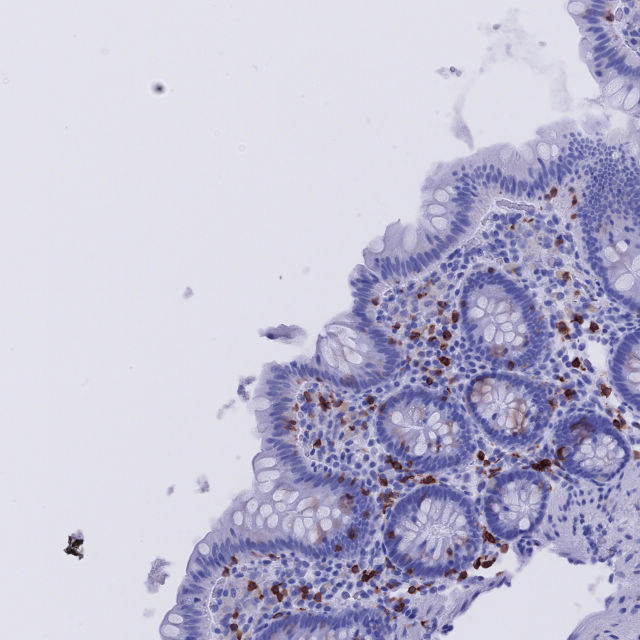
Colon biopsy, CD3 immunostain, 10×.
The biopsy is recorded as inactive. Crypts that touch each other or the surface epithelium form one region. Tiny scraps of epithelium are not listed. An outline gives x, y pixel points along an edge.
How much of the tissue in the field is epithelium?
About 55%.
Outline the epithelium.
616,0 568,0 567,10 580,34 580,57 599,89 586,100 626,114 626,128 606,133 605,113 603,119 565,118 540,128 522,150 501,143 436,167 422,187 417,222 390,225 362,252 348,279 351,307 325,326 313,353 263,368 252,399 260,447 250,487 194,546 175,603 159,626 161,639 209,639 211,587 249,559 282,552 348,559 367,546 375,513 359,480 317,470 297,444 296,393 307,382 361,392 391,379 401,353 376,322 381,294 437,263 496,200 557,198 607,295 639,314 639,59 615,29
262,334 271,339 289,342 298,335 303,334 303,331 295,325 281,324 277,327 269,328
473,274 463,285 459,300 460,327 469,347 494,366 521,368 534,364 551,340 547,320 535,299 496,270
476,376 464,397 484,433 502,446 532,444 543,433 553,410 545,386 507,372
639,329 624,336 608,367 610,379 614,388 622,399 638,412
379,407 374,423 376,437 406,465 422,472 442,472 471,459 474,443 470,425 456,403 445,396 409,389
446,486 427,486 408,495 387,522 388,554 415,577 457,574 471,565 478,551 480,527 472,503
532,470 516,469 502,474 484,498 486,522 503,539 513,540 533,533 545,517 550,487
566,418 554,433 557,457 569,472 590,481 610,481 624,470 631,450 607,419 594,414
391,626 377,608 347,607 333,613 288,614 254,639 390,639